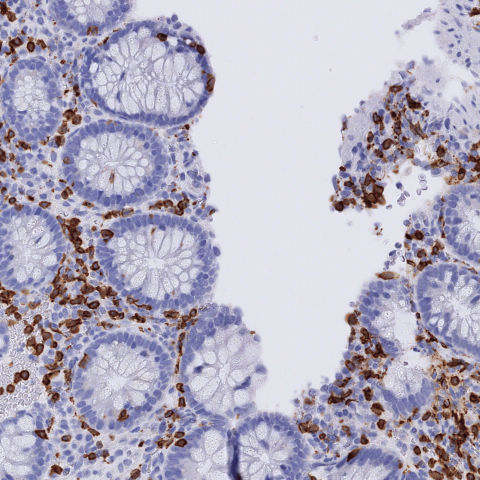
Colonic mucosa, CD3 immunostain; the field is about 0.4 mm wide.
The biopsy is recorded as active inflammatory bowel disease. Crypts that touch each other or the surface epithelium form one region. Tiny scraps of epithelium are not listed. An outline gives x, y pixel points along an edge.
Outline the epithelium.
24,59 1,79 1,108 25,141 45,143 62,116 60,77 44,60
49,0 53,19 63,30 80,37 107,36 87,51 80,69 82,88 98,107 159,127 179,126 200,114 214,90 214,74 206,51 189,35 151,19 118,30 136,0
81,129 63,151 61,168 78,195 109,209 137,206 153,196 168,170 168,156 157,136 114,120
17,204 0,215 0,280 15,291 40,289 58,275 66,262 68,244 57,217 42,206
102,232 98,258 107,279 132,303 176,311 212,296 218,250 199,224 147,213 118,219
458,184 438,201 439,227 456,255 479,266 479,186
0,319 0,365 11,351 13,344 11,327 8,322
132,331 112,332 92,343 73,376 81,415 107,433 128,430 152,413 174,375 169,353 157,341
193,322 183,342 179,382 201,422 171,448 164,479 403,479 401,457 378,446 359,446 312,466 312,450 298,425 279,411 258,408 256,391 268,369 260,357 261,337 246,325 242,311 214,305
478,273 453,263 427,266 416,281 415,294 412,295 400,276 386,272 372,280 358,297 355,305 357,323 380,349 381,374 377,389 386,408 396,418 407,418 421,412 437,394 438,383 434,374 422,367 410,367 400,375 396,373 407,350 395,334 394,313 398,309 409,312 417,309 434,337 479,360
39,407 22,408 0,421 0,479 42,479 48,471 47,417
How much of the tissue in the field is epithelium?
About 50%.